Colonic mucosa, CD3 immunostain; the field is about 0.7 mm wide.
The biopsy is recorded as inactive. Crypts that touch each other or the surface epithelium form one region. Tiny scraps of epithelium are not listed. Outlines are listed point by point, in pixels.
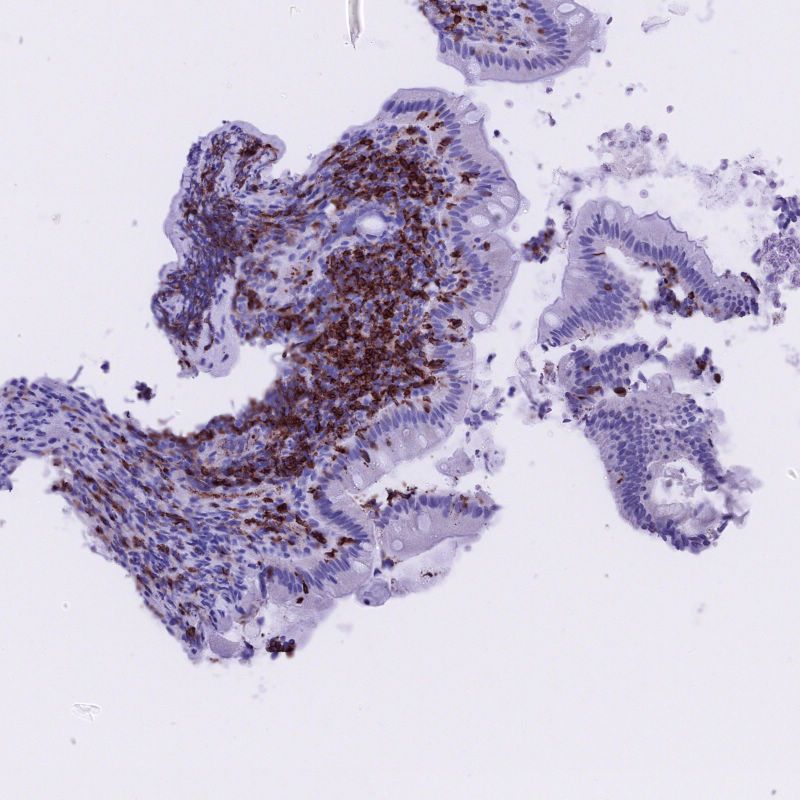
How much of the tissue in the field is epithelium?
About 30%.
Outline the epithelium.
(465, 96) (436, 88) (403, 89) (376, 113) (384, 121) (423, 122) (434, 148) (462, 185) (445, 221) (461, 279) (456, 289) (430, 303) (421, 321) (423, 352) (435, 377) (434, 389) (429, 395) (385, 409) (335, 452) (313, 490) (317, 513) (338, 531) (336, 549) (299, 565) (265, 569) (240, 603) (211, 613) (207, 622) (220, 633) (231, 625) (248, 623) (270, 602) (325, 612) (369, 578) (378, 541) (386, 551) (409, 556) (449, 537) (480, 539) (495, 524) (495, 512) (503, 508) (490, 493) (410, 493) (393, 497) (373, 521) (354, 500) (390, 467) (432, 451) (458, 424) (477, 383) (472, 337) (498, 314) (511, 279) (513, 247) (503, 231) (518, 211) (521, 195) (488, 144) (482, 113)
(599, 27) (574, 0) (521, 0) (535, 49) (440, 38) (438, 52) (440, 59) (469, 83) (534, 82) (585, 65) (589, 54) (600, 45)
(389, 215) (378, 205) (369, 203) (358, 204) (345, 215) (326, 236) (324, 241) (326, 244) (330, 244) (335, 240) (360, 241) (380, 239) (384, 237) (390, 229)
(538, 339) (545, 348) (625, 329) (641, 315) (645, 301) (639, 282) (608, 258) (608, 247) (665, 271) (717, 320) (756, 312) (756, 291) (729, 274) (717, 274) (704, 250) (668, 221) (601, 199) (588, 204) (575, 221) (562, 295) (543, 313)
(571, 352) (560, 363) (560, 381) (570, 410) (599, 451) (622, 515) (675, 547) (698, 551) (707, 546) (721, 513) (706, 502) (658, 503) (653, 489) (658, 478) (674, 471) (672, 463) (685, 459) (702, 473) (706, 490) (722, 494) (729, 504) (736, 502) (734, 492) (746, 487) (735, 471) (721, 466) (712, 415) (702, 411) (692, 393) (678, 391) (665, 373) (648, 377) (645, 390) (634, 397) (604, 397) (607, 390) (626, 384) (641, 365) (665, 364) (654, 347) (641, 342) (601, 353)